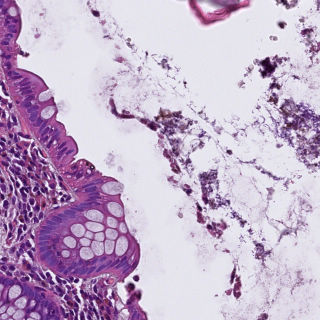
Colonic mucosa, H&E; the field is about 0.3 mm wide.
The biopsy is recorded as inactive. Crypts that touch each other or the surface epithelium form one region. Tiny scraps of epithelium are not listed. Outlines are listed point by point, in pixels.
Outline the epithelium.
0,0 0,67 6,89 23,123 72,194 70,203 39,226 36,253 44,266 66,278 124,280 138,267 142,255 127,224 122,184 77,157 79,149 57,118 60,111 50,89 39,76 18,65 23,55 18,44 21,9 16,0
0,274 0,319 63,319 60,306 50,294 25,281
139,306 138,298 135,294 130,295 125,300 121,299 119,296 116,296 114,298 114,300 119,304 119,307 115,313 115,317 112,319 147,319
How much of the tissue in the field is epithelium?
About 25%.